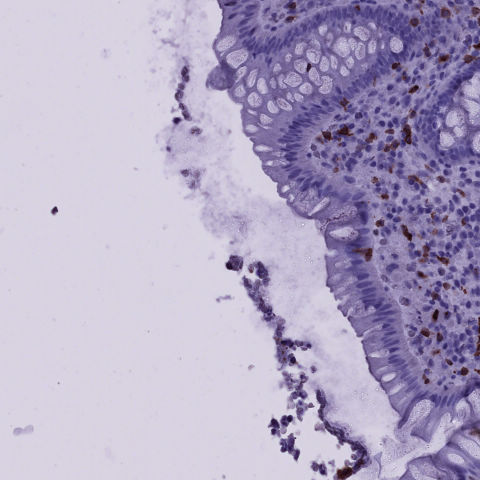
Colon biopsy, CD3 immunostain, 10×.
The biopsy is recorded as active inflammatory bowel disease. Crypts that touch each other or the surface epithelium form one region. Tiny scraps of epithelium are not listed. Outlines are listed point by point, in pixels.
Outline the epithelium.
215,0 220,25 211,49 217,64 206,82 239,108 241,131 295,217 319,230 325,283 396,416 393,434 403,449 424,451 390,479 479,479 479,376 450,386 429,379 376,265 371,197 326,172 311,152 314,139 340,112 387,81 418,48 449,42 449,12 351,3 272,30 262,18 263,0
479,60 452,78 417,129 423,146 441,162 479,161
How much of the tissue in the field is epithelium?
About 45%.